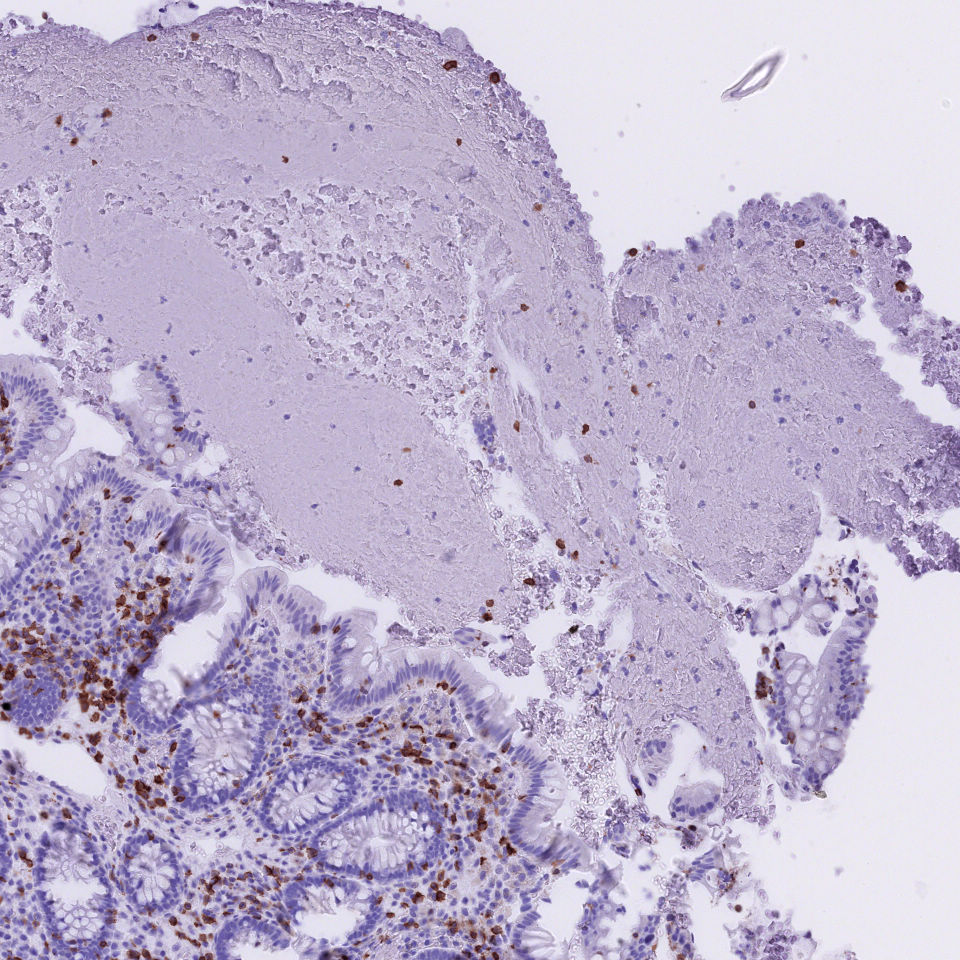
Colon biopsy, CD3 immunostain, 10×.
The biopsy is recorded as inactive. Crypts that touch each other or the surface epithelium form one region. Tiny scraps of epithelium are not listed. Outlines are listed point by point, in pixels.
Epithelium:
166,353 138,356 138,397 107,403 128,436 124,452 87,448 59,462 75,435 64,390 33,355 0,354 0,412 16,407 23,415 15,449 0,467 0,604 92,493 105,502 109,560 125,559 152,538 162,554 194,571 189,599 174,615 178,623 216,615 225,604 222,591 235,568 231,544 203,510 231,506 234,494 194,467 206,457 210,435 191,425
110,588 106,583 87,578 72,583 60,607 63,616 76,621 95,617 109,600
238,580 240,610 225,617 214,660 204,663 197,677 178,677 184,693 192,693 225,671 259,614 275,617 292,639 329,638 332,709 356,714 419,687 440,688 455,696 475,732 520,773 518,803 507,824 513,844 542,865 564,871 592,868 589,847 554,822 564,803 560,795 564,777 556,759 538,745 517,714 505,714 509,704 498,688 455,652 444,658 438,651 423,651 412,660 391,636 379,645 371,633 377,625 373,611 357,609 325,619 325,603 291,584 277,568 259,567
828,585 814,575 807,575 787,595 771,601 759,619 767,623 773,634 791,631 804,618 807,631 823,636 832,624 832,616 838,611 837,599
867,586 816,663 783,642 774,649 772,703 766,711 793,766 816,790 842,763 847,736 868,694 870,668 863,655 879,599
54,677 10,678 0,685 1,718 21,731 31,733 52,724 65,705 65,693
152,648 124,679 127,713 147,734 178,731 173,792 182,807 223,807 258,775 283,714 281,687 274,675 260,672 210,695 176,700 162,680 145,674 161,663 160,650
363,774 325,757 295,759 263,796 259,819 277,835 304,833 351,804
668,737 658,737 644,746 639,754 639,763 647,779 658,781 670,765 672,744
0,811 0,895 7,882 9,871 13,867 13,851 6,831 6,823
57,821 35,852 38,901 58,959 100,959 116,923 114,888 85,825; excluding 50,886 57,879 62,883 68,883 72,879 75,882 80,881 85,884 94,882 99,887 103,888 104,893 99,894 95,892 85,901 78,899 75,905 71,905 70,908 66,910 62,899 59,897 57,899 54,898
148,833 129,840 122,850 121,891 139,911 159,914 179,902 182,868 172,847
381,900 375,892 356,883 326,875 301,876 285,890 282,927 251,916 232,920 215,938 216,959 242,959 240,954 234,953 239,944 271,953 291,947 300,959 331,959 326,944 301,931 304,917 310,913 332,915 335,913 333,903 337,908 344,906 350,912 358,912 353,927 345,934 347,940 355,941 370,934 380,923
444,818 428,795 403,789 321,829 308,853 328,871 379,883 409,881 443,855
525,897 521,915 512,931 511,945 520,959 572,959 573,948 568,943 563,945 562,953 554,957 550,951 542,955 534,953 542,948 554,947 555,939 538,923 542,916 537,909 543,901 543,896 540,894
596,874 590,885 593,898 585,906 577,926 576,944 584,959 592,959 595,956 601,959 656,959 662,920 653,914 642,914 628,939 620,937 616,946 611,947 601,942 611,932 611,928 603,921 607,919 615,922 617,916 624,911 623,907 610,896 614,886 621,883 623,868 617,864 611,870 605,869 602,873
602,836 601,842 622,858 631,857 638,850 637,842 624,833 620,823 616,823
722,789 708,782 682,786 675,791 670,807 685,819 703,819 721,806
719,845 699,856 692,867 692,881 697,885 701,884 711,892 727,890 734,884 733,873
669,924 666,929 666,935 670,947 686,957 690,957 697,951 697,947 691,941 685,930 675,923
Epithelium makes up about 20% of the tissue, in 20 regions, 7 cut by the border.